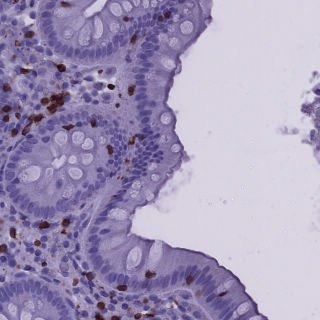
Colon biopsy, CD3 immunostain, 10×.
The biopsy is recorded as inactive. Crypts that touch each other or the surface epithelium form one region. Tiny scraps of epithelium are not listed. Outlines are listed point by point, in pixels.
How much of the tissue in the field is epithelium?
About 65%.
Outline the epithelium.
(0, 73) (0, 135) (16, 107) (14, 87) (9, 78)
(41, 0) (37, 24) (47, 45) (74, 63) (120, 64) (118, 108) (68, 109) (29, 132) (4, 170) (12, 203) (52, 219) (104, 196) (84, 243) (103, 282) (130, 292) (189, 290) (212, 319) (269, 319) (211, 256) (133, 230) (136, 213) (157, 200) (186, 158) (169, 100) (212, 0)
(0, 287) (0, 319) (73, 319) (64, 295) (37, 278) (19, 278)